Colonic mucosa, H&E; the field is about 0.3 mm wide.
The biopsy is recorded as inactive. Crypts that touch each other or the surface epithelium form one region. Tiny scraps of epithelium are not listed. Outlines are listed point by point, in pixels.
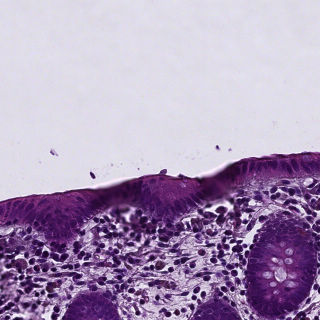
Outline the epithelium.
(319, 152) (246, 158) (202, 177) (146, 175) (106, 187) (11, 198) (0, 202) (0, 228) (29, 226) (46, 239) (63, 243) (113, 207) (140, 207) (160, 219) (173, 220) (245, 185) (319, 179)
(282, 215) (267, 221) (245, 273) (248, 301) (266, 319) (283, 319) (296, 311) (318, 273) (314, 245) (296, 219)
(63, 319) (121, 319) (115, 305) (103, 292) (81, 293) (68, 307)
(192, 318) (241, 319) (238, 313) (231, 306) (220, 299) (212, 299) (204, 303) (197, 310)
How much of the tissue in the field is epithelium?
About 40%.